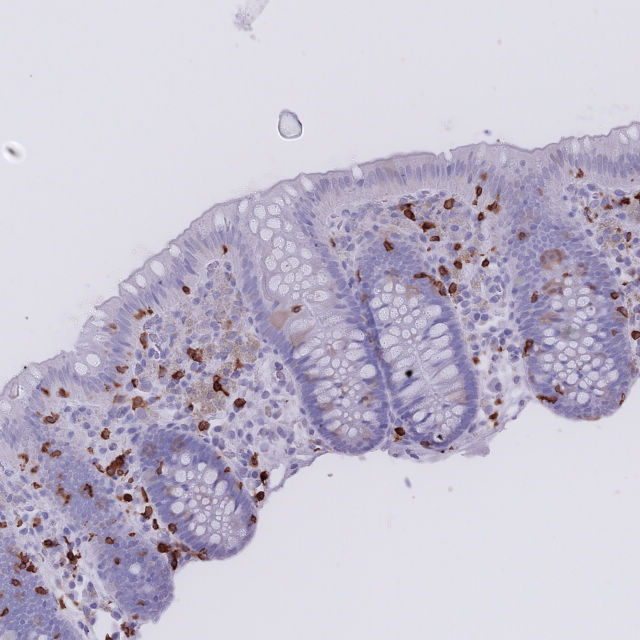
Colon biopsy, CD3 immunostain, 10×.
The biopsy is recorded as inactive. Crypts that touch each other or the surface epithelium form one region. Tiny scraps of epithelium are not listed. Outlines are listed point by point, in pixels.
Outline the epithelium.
639,120 533,148 481,141 302,172 214,204 120,283 73,350 33,362 5,384 0,456 23,462 40,495 87,534 97,576 122,612 159,619 175,598 171,566 135,530 54,408 115,398 143,325 190,295 208,263 226,257 256,331 335,453 375,452 392,411 415,444 449,449 479,417 481,380 418,243 389,234 365,245 353,287 327,236 328,218 344,202 456,191 488,216 491,244 511,269 526,381 538,400 573,422 611,417 638,373 629,317 611,266 562,192 579,179 639,184
150,429 137,449 138,466 160,521 204,560 240,555 255,538 259,514 225,458 178,427
0,518 0,637 87,639
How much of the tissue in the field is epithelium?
About 65%.